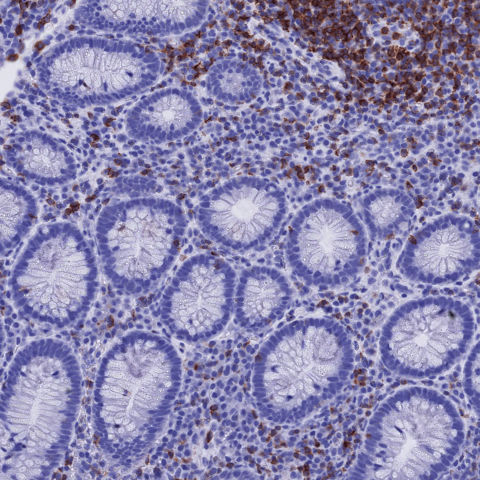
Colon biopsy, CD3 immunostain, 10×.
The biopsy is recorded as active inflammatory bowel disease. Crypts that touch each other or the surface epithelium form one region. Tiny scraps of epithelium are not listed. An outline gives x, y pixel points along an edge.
Epithelium makes up about 45% of the tissue, in 19 regions, 6 cut by the border.
Epithelium:
(37, 69) (49, 95) (67, 105) (87, 107) (143, 91) (159, 78) (161, 63) (146, 47) (80, 36) (52, 48)
(74, 18) (97, 30) (177, 34) (207, 16) (208, 0) (83, 0)
(200, 104) (186, 90) (165, 89) (149, 96) (130, 111) (127, 128) (132, 136) (140, 140) (177, 140) (199, 125) (202, 118)
(217, 63) (207, 77) (208, 89) (215, 97) (227, 103) (243, 104) (259, 93) (261, 78) (254, 68) (231, 58)
(0, 178) (0, 255) (14, 247) (28, 233) (37, 214) (37, 204) (32, 195) (21, 186)
(5, 148) (9, 165) (22, 176) (40, 184) (62, 185) (75, 173) (76, 164) (72, 154) (46, 133) (37, 130) (22, 132)
(57, 223) (29, 242) (13, 270) (10, 285) (15, 303) (25, 314) (40, 322) (65, 326) (85, 318) (97, 292) (98, 269) (80, 231) (71, 224)
(121, 175) (111, 191) (131, 198) (104, 209) (96, 238) (107, 276) (119, 289) (136, 294) (151, 288) (171, 266) (186, 220) (179, 207) (154, 196) (160, 189) (158, 182)
(159, 314) (169, 330) (189, 343) (206, 342) (222, 331) (232, 313) (241, 326) (251, 332) (271, 325) (289, 307) (293, 293) (285, 277) (274, 269) (257, 266) (246, 270) (237, 280) (227, 263) (200, 254) (185, 262) (165, 291)
(270, 181) (243, 176) (205, 195) (197, 211) (203, 231) (217, 243) (237, 251) (264, 244) (287, 211) (285, 196)
(324, 198) (297, 214) (288, 233) (286, 254) (294, 271) (308, 283) (340, 287) (362, 269) (367, 240) (351, 207)
(395, 188) (376, 190) (366, 196) (361, 203) (362, 213) (368, 228) (383, 239) (398, 233) (414, 213) (414, 204) (410, 197) (402, 190)
(473, 221) (446, 215) (417, 232) (400, 258) (405, 275) (417, 282) (435, 284) (469, 276) (479, 266) (479, 230)
(59, 341) (31, 343) (9, 369) (0, 392) (0, 479) (49, 479) (68, 449) (82, 378) (77, 359)
(132, 332) (112, 346) (93, 392) (95, 439) (126, 468) (139, 463) (163, 431) (181, 383) (177, 352) (164, 336)
(338, 323) (326, 318) (300, 320) (264, 344) (255, 359) (252, 382) (257, 408) (265, 418) (276, 423) (298, 422) (341, 390) (352, 370) (354, 351)
(468, 305) (444, 297) (405, 303) (382, 330) (382, 360) (393, 371) (414, 378) (444, 372) (461, 357) (472, 338) (474, 317)
(479, 341) (464, 361) (464, 392) (479, 414)
(457, 410) (429, 389) (398, 392) (371, 418) (346, 479) (437, 479) (464, 441)